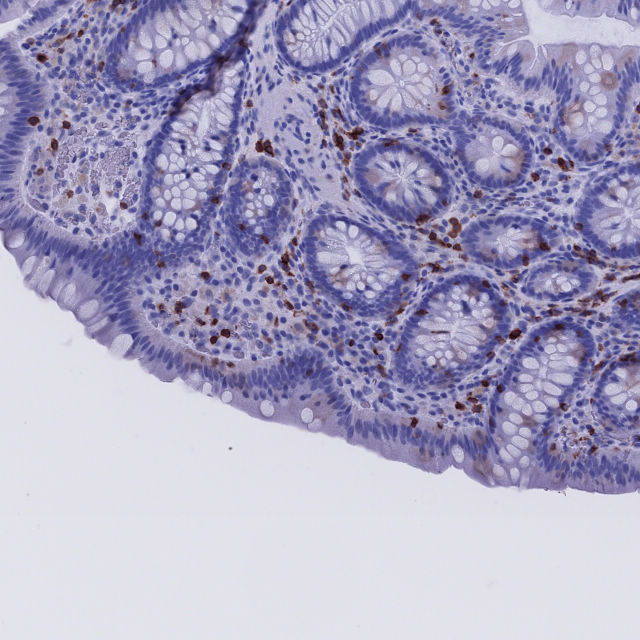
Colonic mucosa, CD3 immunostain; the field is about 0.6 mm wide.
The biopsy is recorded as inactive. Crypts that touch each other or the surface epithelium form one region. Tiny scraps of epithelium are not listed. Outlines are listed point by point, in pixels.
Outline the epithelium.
0,39 1,241 16,256 26,285 71,312 101,346 163,382 180,381 253,418 367,447 428,473 455,468 488,487 639,493 639,452 568,451 555,436 595,353 592,335 574,322 535,329 497,381 486,426 457,431 359,408 315,349 256,363 224,362 165,337 139,306 144,286 188,266 210,231 235,156 250,69 246,42 263,0 150,0 109,42 104,70 119,89 161,89 201,68 205,75 178,93 152,138 134,225 104,241 66,233 26,204 23,166 48,103 47,84 14,38
0,24 17,20 19,33 32,33 76,0 0,0
275,27 277,49 291,67 324,73 408,16 441,20 470,45 481,72 517,95 550,101 552,137 587,165 611,150 639,96 639,45 536,45 527,0 296,0
357,64 349,95 363,120 384,129 448,128 456,155 473,183 498,190 524,180 534,160 527,134 500,116 463,110 450,68 429,41 402,34 379,44
534,0 544,11 556,16 606,17 639,30 639,0
252,157 235,171 224,208 224,225 233,249 249,258 261,258 269,254 291,216 292,186 281,166
314,218 305,229 302,248 307,268 324,295 368,319 381,319 399,309 418,273 409,249 386,232 347,215
357,156 353,177 358,189 390,218 424,223 448,209 452,198 450,176 427,150 390,139 369,146
461,238 464,251 475,261 503,270 524,266 552,251 558,243 551,227 536,218 515,214 482,218 473,222
639,161 602,176 577,205 577,229 605,256 639,258
488,282 460,274 422,298 393,353 393,369 402,385 415,390 440,388 478,370 509,332 511,315
523,289 539,301 565,301 587,292 594,284 594,276 580,265 554,261 533,269
636,353 613,362 600,377 592,394 599,417 618,433 639,425 639,354
639,287 622,295 613,304 613,317 623,327 639,328
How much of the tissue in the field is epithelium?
About 60%.